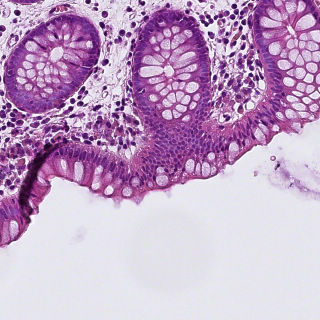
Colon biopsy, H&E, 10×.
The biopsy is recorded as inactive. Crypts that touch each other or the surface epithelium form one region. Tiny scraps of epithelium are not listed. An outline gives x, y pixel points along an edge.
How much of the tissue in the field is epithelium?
About 60%.
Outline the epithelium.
(314, 1) (259, 1) (252, 35) (264, 70) (265, 94) (255, 108) (228, 124) (211, 114) (212, 65) (198, 23) (180, 10) (158, 11) (140, 31) (133, 51) (132, 96) (144, 128) (140, 148) (125, 158) (70, 141) (46, 146) (29, 166) (18, 193) (0, 201) (0, 248) (27, 230) (55, 177) (100, 197) (139, 202) (150, 192) (211, 178) (279, 133) (294, 133) (319, 116) (319, 10)
(89, 19) (62, 14) (23, 38) (4, 68) (7, 94) (16, 106) (33, 114) (61, 107) (91, 75) (102, 42)